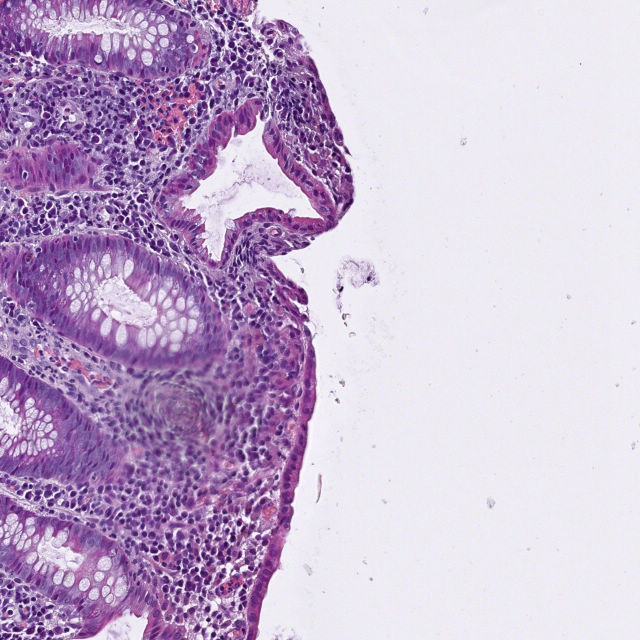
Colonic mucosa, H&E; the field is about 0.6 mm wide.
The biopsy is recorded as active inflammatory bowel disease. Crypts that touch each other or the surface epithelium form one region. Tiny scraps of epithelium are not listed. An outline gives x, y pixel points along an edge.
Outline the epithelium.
0,4 2,46 54,65 85,65 143,80 171,78 194,66 206,46 196,23 156,0; excluding 117,29 116,32 109,35 110,48 108,50 105,50 103,48 103,35 96,34 93,32 80,32 76,34 67,33 62,36 56,36 49,32 51,28 55,26 63,27 68,21 71,20 88,22 92,19 109,22
260,99 211,123 157,203 161,219 207,265 226,263 256,225 316,236 339,220 329,192 296,159; excluding 260,120 264,123 262,142 267,152 307,197 318,216 298,216 273,207 248,212 225,230 220,257 213,259 204,244 208,231 205,221 196,209 183,204 183,198 190,197 200,181 213,174 220,159 219,151 233,138 252,131
0,253 0,279 15,299 107,359 147,370 194,368 226,351 225,324 206,292 181,266 127,239 82,233; excluding 98,288 110,279 121,278 133,294 156,309 156,317 152,322 142,325 120,321 112,317 104,306 98,304 96,296
98,186 94,181 94,165 82,150 71,144 17,155 2,171 14,188 24,192 92,190
0,355 0,399 19,422 12,435 0,425 0,470 76,485 114,477 124,455 118,443 58,389
313,350 308,353 306,359 304,394 300,407 299,426 296,442 281,477 277,519 270,531 267,552 249,599 247,611 248,636 246,639 256,639 259,634 258,625 262,602 267,593 270,579 281,566 282,550 291,528 291,520 294,514 292,503 295,496 295,488 299,483 308,441 308,422 314,412 317,399 316,355
0,493 0,564 51,601 78,611 83,624 78,639 94,636 127,613 147,620 142,639 189,639 165,620 118,543; excluding 48,530 51,531 51,535 55,538 60,534 64,534 65,538 61,542 61,545 83,557 82,563 76,569 68,568 62,570 53,562 40,557 38,545 46,539
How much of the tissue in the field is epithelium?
About 35%.